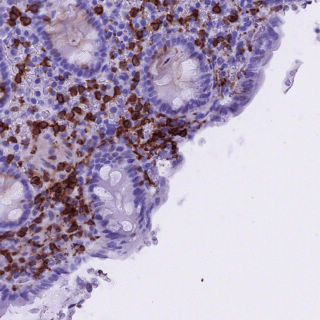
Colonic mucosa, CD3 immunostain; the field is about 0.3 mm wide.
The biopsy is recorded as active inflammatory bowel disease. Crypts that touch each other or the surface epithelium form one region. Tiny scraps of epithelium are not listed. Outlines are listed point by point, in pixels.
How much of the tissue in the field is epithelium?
About 35%.
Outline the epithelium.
(0, 37) (0, 109) (5, 106) (10, 98) (11, 79) (5, 49)
(23, 0) (32, 27) (58, 66) (82, 78) (101, 71) (111, 40) (88, 0)
(156, 35) (145, 49) (140, 86) (148, 103) (169, 116) (206, 106) (213, 93) (213, 77) (195, 44) (180, 34)
(277, 15) (267, 19) (255, 34) (229, 103) (218, 106) (211, 115) (213, 124) (222, 125) (240, 113) (262, 87) (265, 70) (282, 39) (283, 20)
(0, 164) (0, 229) (14, 229) (30, 216) (33, 192) (20, 171)
(168, 182) (160, 178) (156, 191) (151, 193) (147, 176) (128, 149) (109, 144) (94, 151) (86, 166) (85, 200) (102, 239) (55, 263) (51, 273) (37, 281) (16, 286) (0, 282) (0, 318) (42, 299) (56, 284) (64, 283) (73, 271) (92, 259) (123, 258) (135, 253) (149, 237) (151, 214) (168, 197)